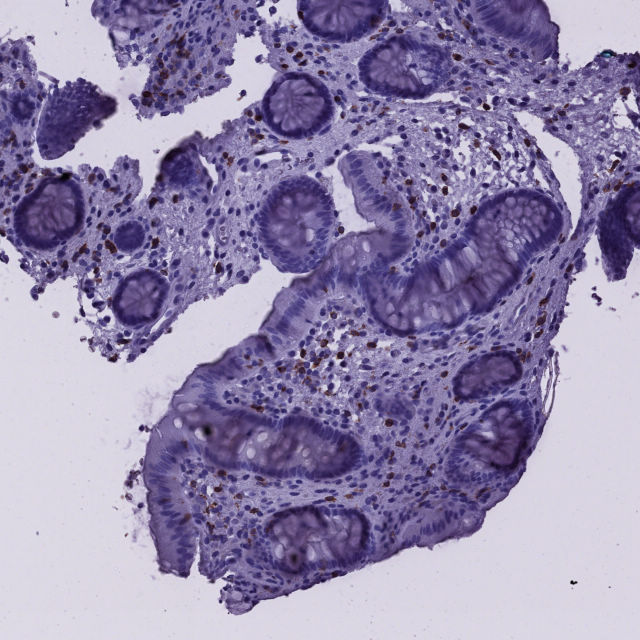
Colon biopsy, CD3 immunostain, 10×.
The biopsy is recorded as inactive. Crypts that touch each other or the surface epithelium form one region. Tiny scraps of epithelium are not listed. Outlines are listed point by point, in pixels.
Epithelium:
16,95 10,105 12,115 19,121 29,120 32,117 35,109 35,104 29,99 26,94
115,101 102,95 96,85 83,78 68,82 63,89 55,88 38,129 37,142 41,152 56,157 69,150 89,124 101,122 115,111
290,71 276,79 266,92 262,103 263,119 278,135 287,139 308,139 333,117 331,96 326,86 315,77
298,12 312,34 328,42 349,43 363,38 379,25 387,2 298,0
359,63 361,80 385,97 429,97 451,80 454,70 442,49 413,35 390,37 374,46
472,0 472,13 489,32 521,46 536,59 547,60 557,50 542,0
67,176 46,177 14,213 16,235 34,250 52,251 83,227 85,196 80,185
136,221 129,221 121,225 115,231 114,242 122,251 133,251 140,247 145,240 146,231 142,225
560,207 532,189 504,191 484,201 443,252 406,276 395,265 412,246 411,215 367,152 352,149 338,163 357,213 372,225 343,232 323,184 304,175 277,184 256,217 258,235 280,270 305,275 303,285 284,287 257,333 193,372 152,433 143,479 160,571 184,575 199,543 180,480 188,458 309,481 341,477 363,458 355,437 306,414 271,418 226,406 227,386 288,351 332,296 358,295 393,337 454,329 489,312 564,227
198,154 185,151 171,161 161,163 153,190 158,194 163,194 179,188 191,188 203,184 209,173
639,181 620,190 596,224 602,252 617,280 624,277 633,250 639,248
150,269 135,271 124,277 113,289 112,310 119,322 132,329 139,329 157,321 171,290 161,285 161,276
521,360 508,350 482,354 466,363 453,379 453,391 461,400 475,400 497,394 521,378
247,545 258,565 284,576 353,569 376,553 364,514 355,508 332,505 281,510 265,522 258,539
484,509 473,498 461,504 447,503 437,509 427,509 415,518 403,543 438,545 470,535 482,525
528,401 510,398 497,402 452,441 445,475 453,485 476,489 500,479 527,449 533,434 534,416
Epithelium makes up about 35% of the tissue, in 16 regions, 3 cut by the border.